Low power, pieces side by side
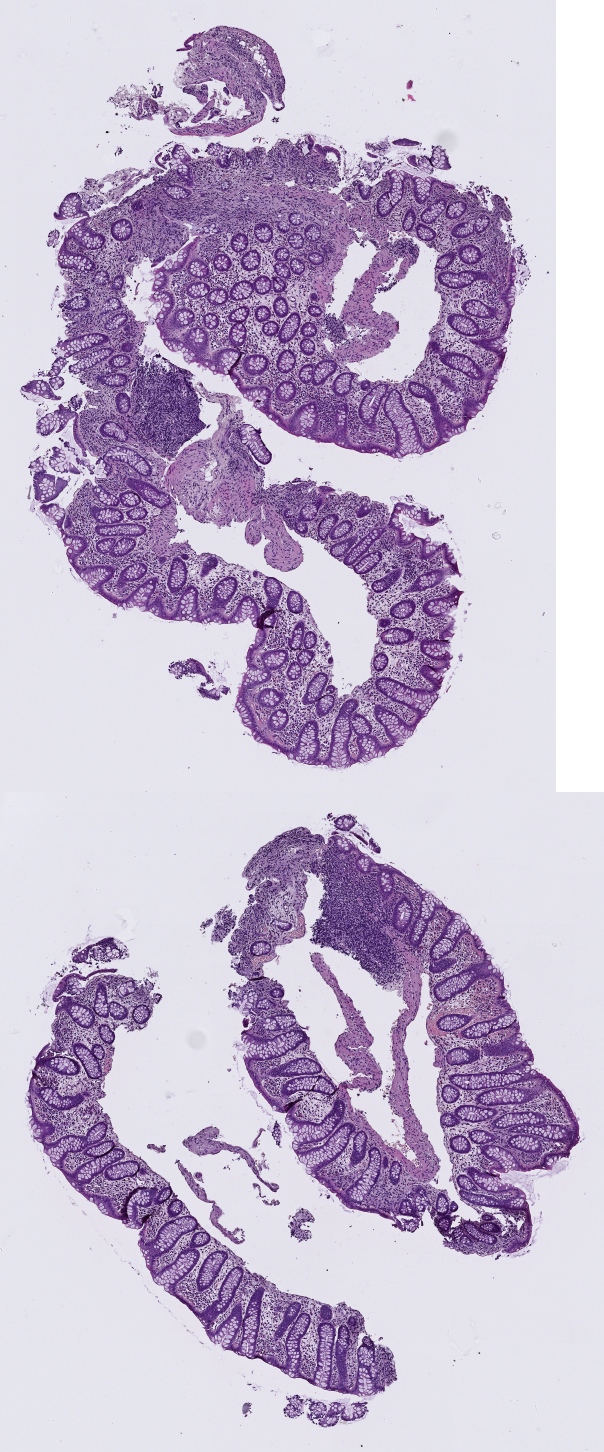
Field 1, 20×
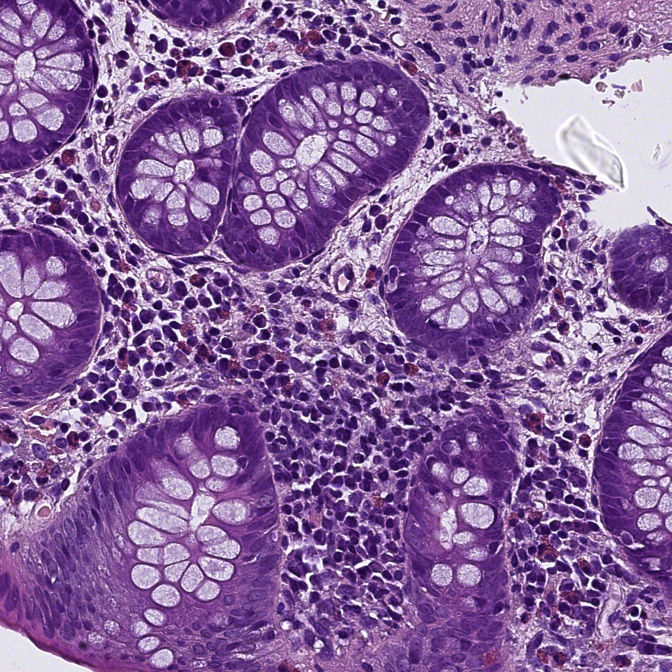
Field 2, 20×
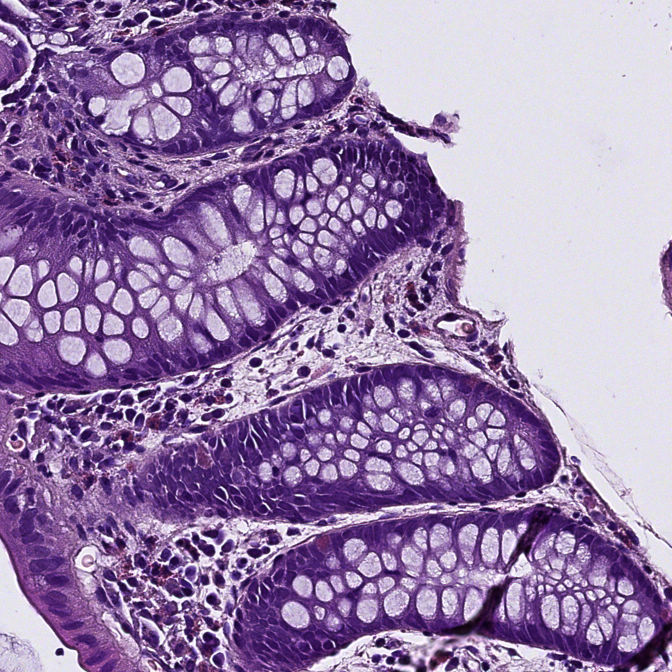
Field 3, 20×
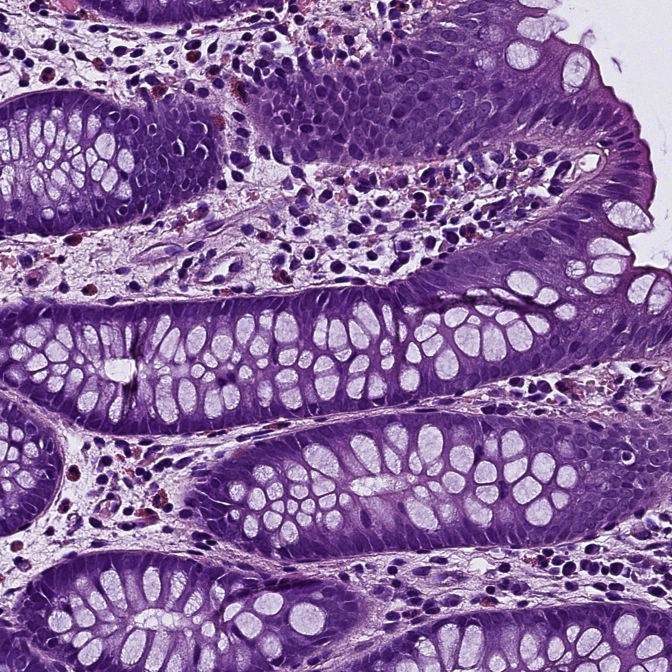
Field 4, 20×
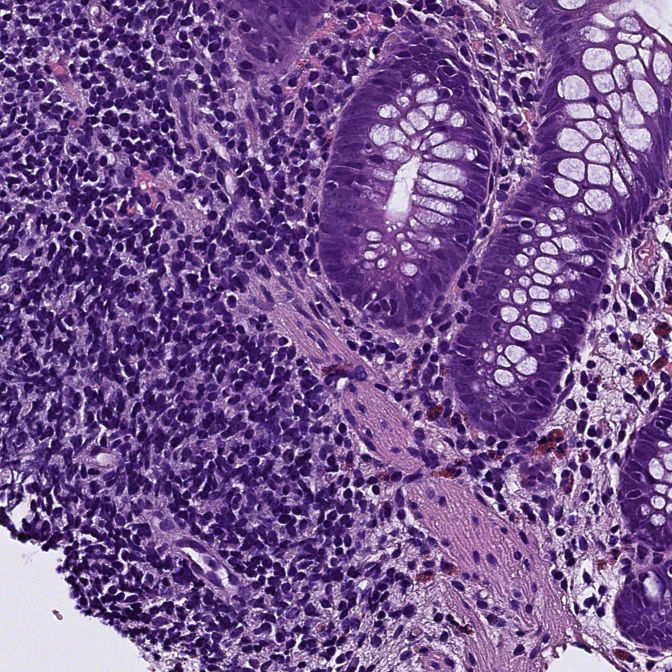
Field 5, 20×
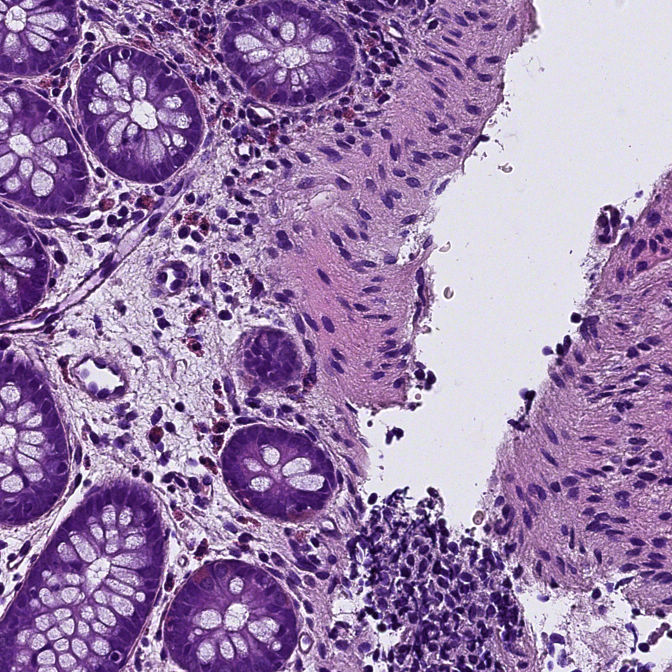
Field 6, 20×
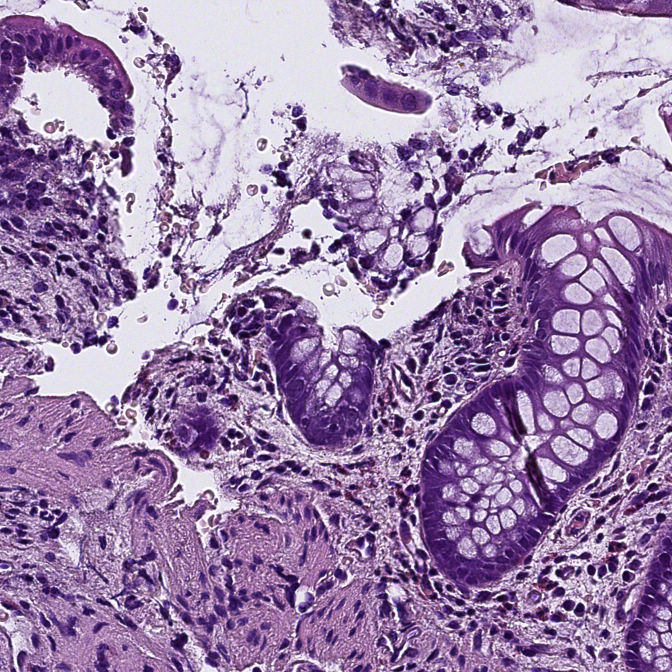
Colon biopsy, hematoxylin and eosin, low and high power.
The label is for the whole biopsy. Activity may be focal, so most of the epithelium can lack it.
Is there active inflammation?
Colonic mucosa without active inflammation.